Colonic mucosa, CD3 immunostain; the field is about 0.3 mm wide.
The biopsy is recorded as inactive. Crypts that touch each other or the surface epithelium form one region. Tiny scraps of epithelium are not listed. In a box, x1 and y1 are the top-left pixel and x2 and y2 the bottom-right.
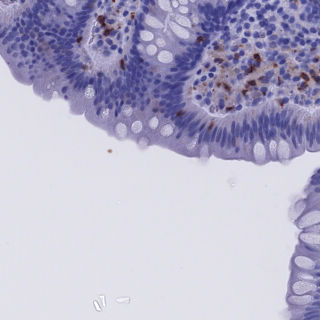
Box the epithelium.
x1=0 y1=0 x2=319 y2=165
x1=285 y1=167 x2=319 y2=319
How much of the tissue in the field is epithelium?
About 65%.